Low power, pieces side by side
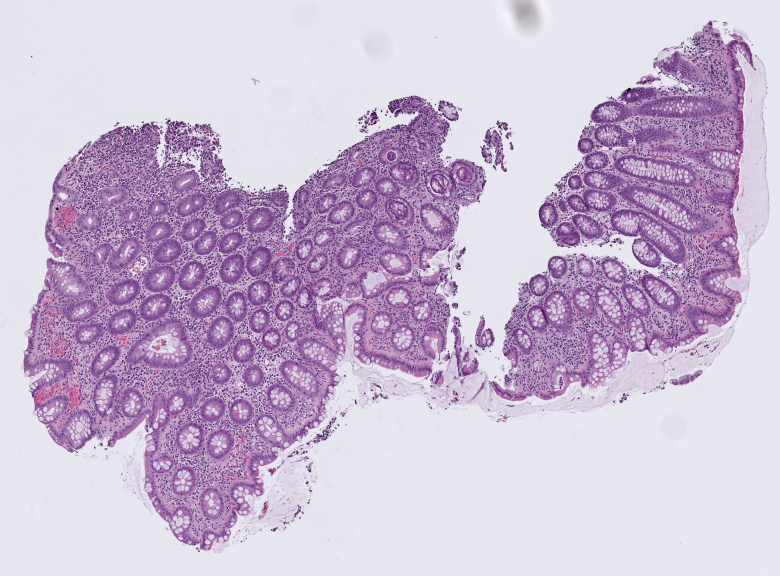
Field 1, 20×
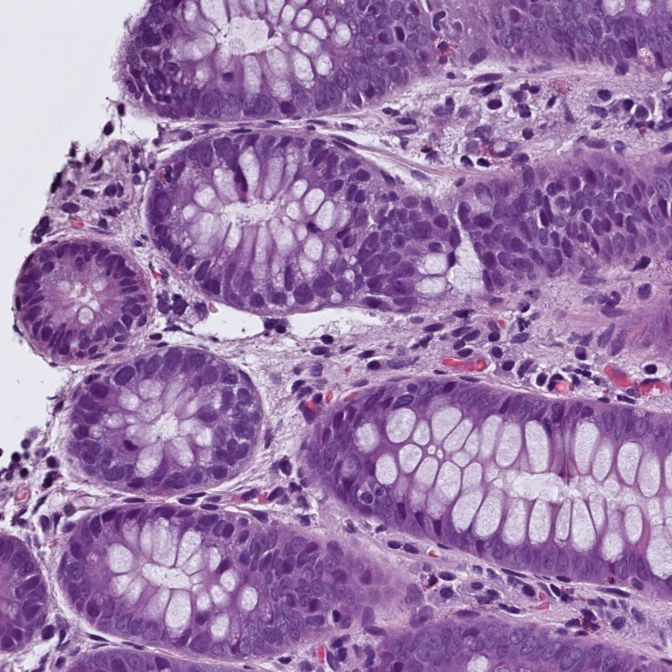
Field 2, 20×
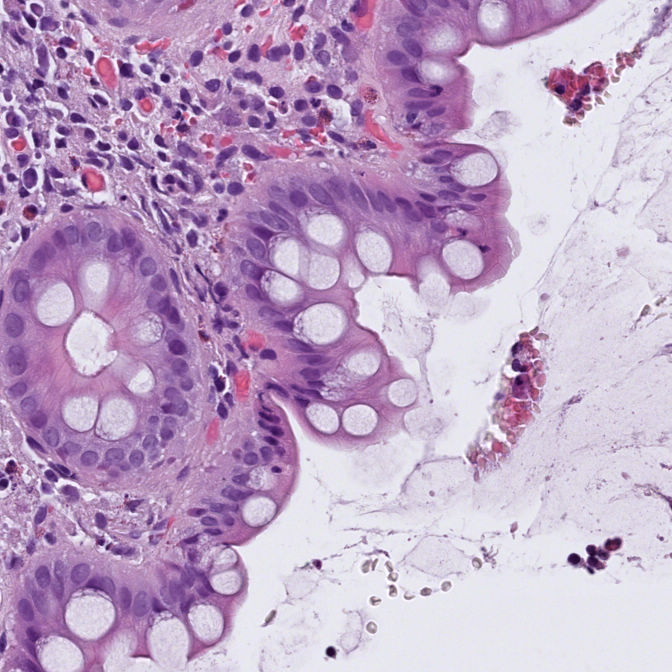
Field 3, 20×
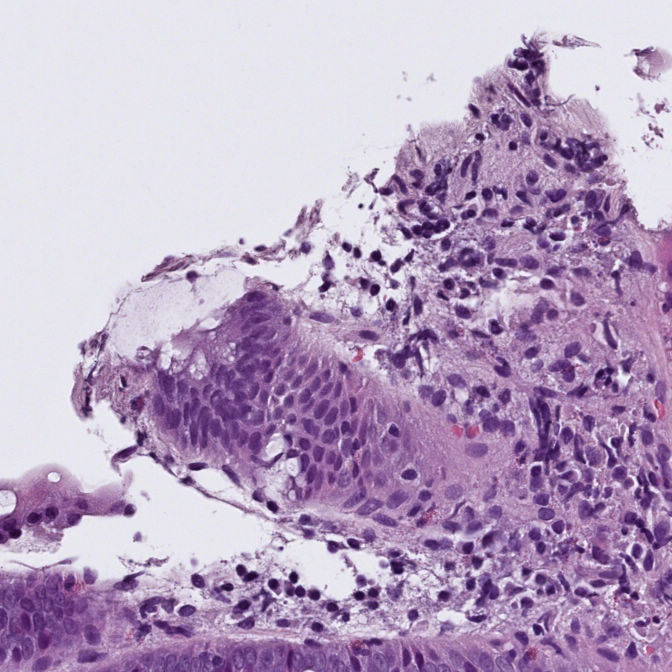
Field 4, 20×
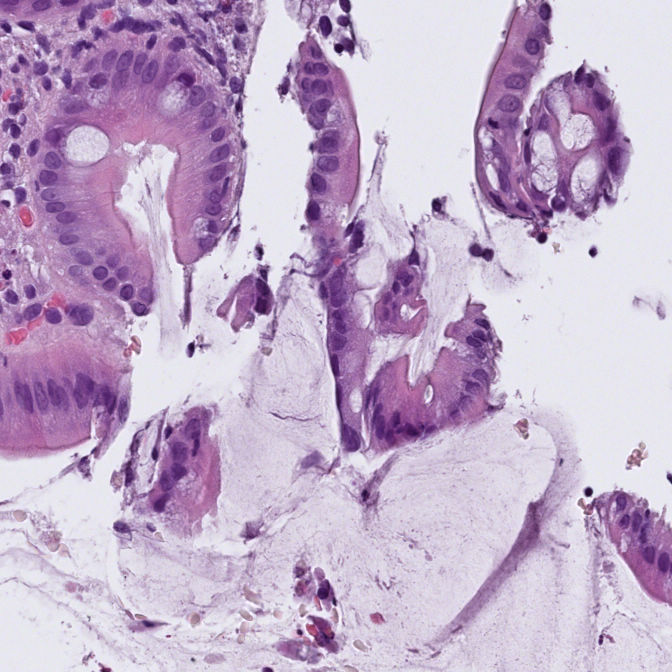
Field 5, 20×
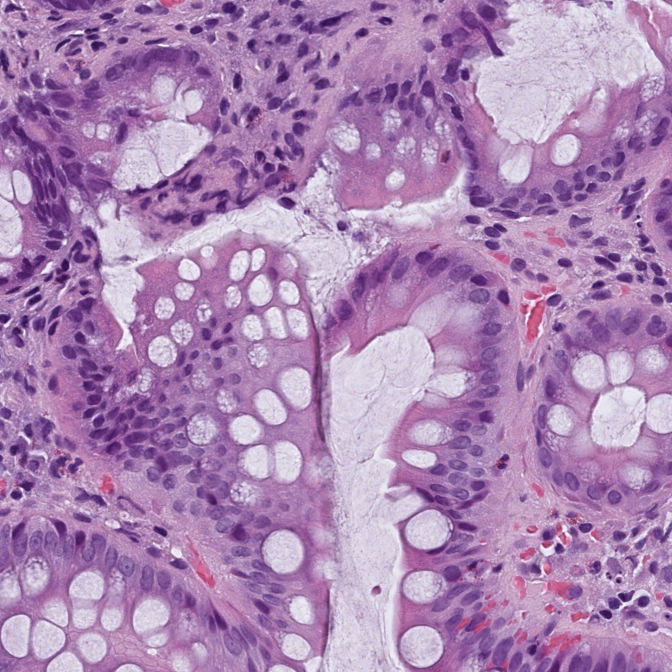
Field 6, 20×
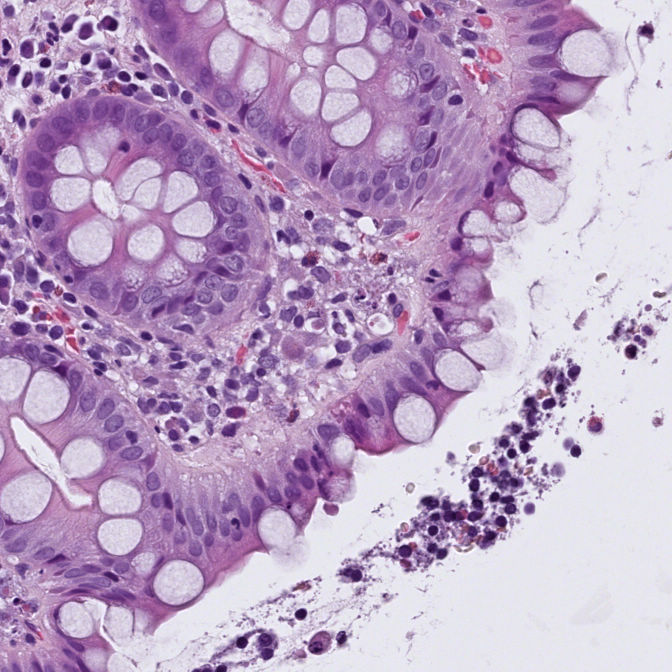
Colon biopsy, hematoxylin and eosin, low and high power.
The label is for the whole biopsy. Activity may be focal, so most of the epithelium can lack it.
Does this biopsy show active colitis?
Active colitis: neutrophils are present within the epithelium.